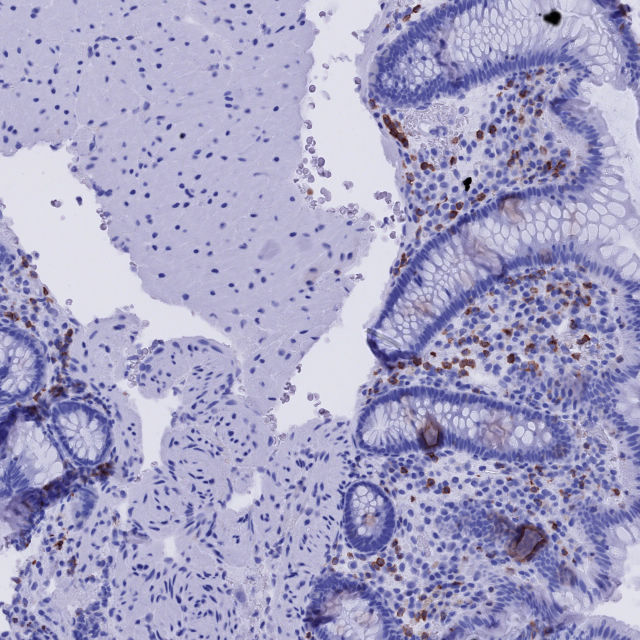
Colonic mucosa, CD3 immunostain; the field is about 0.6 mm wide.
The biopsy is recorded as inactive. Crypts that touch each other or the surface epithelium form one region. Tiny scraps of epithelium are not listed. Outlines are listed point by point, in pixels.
Epithelium makes up about 30% of the tissue, in 6 regions, 4 cut by the border.
Epithelium:
449,0 378,55 368,97 413,108 462,99 512,73 565,67 549,109 576,147 577,164 565,181 502,194 428,240 388,294 367,343 383,363 416,358 519,269 569,265 601,280 619,301 624,351 616,364 579,375 572,391 617,441 627,491 617,504 571,505 588,549 586,573 559,556 538,523 479,504 460,508 454,522 462,532 501,547 535,578 490,571 490,601 441,639 639,639 626,623 591,614 617,596 629,548 639,543 639,256 621,244 622,232 638,230 639,211 621,146 591,95 606,85 633,94 639,144 639,37 622,0
13,325 0,324 0,407 40,390 49,362 41,343
96,409 67,402 47,418 30,406 15,407 0,417 0,529 5,547 25,548 46,511 70,493 75,495 71,511 77,527 83,528 92,517 97,492 74,466 101,463 113,445 112,424
363,478 356,481 342,499 342,525 345,535 356,549 364,553 377,552 395,533 396,508 380,486
355,428 360,448 373,456 449,448 484,461 565,459 575,447 570,425 556,416 428,386 400,388 365,404
316,582 306,614 318,639 404,639 387,605 366,584 339,575